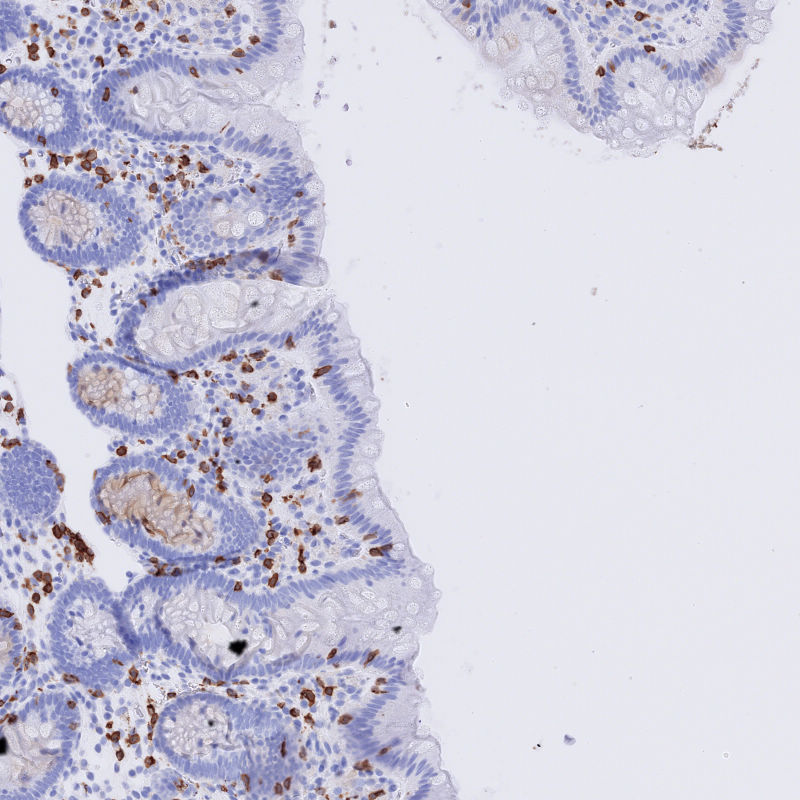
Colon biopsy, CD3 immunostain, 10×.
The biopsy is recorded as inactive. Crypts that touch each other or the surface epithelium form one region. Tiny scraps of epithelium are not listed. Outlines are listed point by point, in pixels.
Epithelium:
0,72 1,126 32,146 70,152 78,146 84,130 83,112 64,81 28,66
0,0 0,51 9,51 27,36 27,17 14,0
250,0 255,24 244,45 223,55 153,52 110,71 92,93 94,115 114,132 153,146 207,145 260,169 170,211 181,245 240,252 192,260 160,279 123,315 111,350 84,352 65,380 93,427 159,440 196,419 196,396 180,380 255,347 303,351 336,431 334,521 365,552 337,570 248,589 212,567 259,543 257,517 163,456 126,453 94,473 94,516 107,536 174,568 121,592 99,577 75,580 47,615 48,651 58,675 97,696 117,689 145,656 162,655 219,685 356,667 375,677 365,701 341,721 355,762 405,782 404,799 459,799 441,768 438,739 419,727 425,689 412,666 415,632 433,628 441,592 415,559 375,471 382,431 371,364 334,294 313,306 282,301 288,284 320,287 329,276 320,255 324,188 303,150 301,124 274,110 274,98 262,101 296,80 304,27 296,0; excluding 205,623 222,623 228,629 233,639 231,641 228,641 225,645 219,645 210,642 207,635 202,639 201,637 203,634 203,630 205,629
425,0 501,71 504,98 522,96 519,107 531,105 537,119 554,112 634,157 678,133 686,145 705,142 692,136 696,112 727,67 763,41 774,9 770,0 714,0 714,30 696,53 629,45 593,70 567,17 544,0
622,0 648,16 659,18 680,13 701,3 701,0
30,181 18,219 30,248 47,261 111,271 130,263 144,245 148,228 134,198 90,177 51,174
25,439 0,457 0,503 22,517 34,519 58,509 66,477 53,453 41,443
319,437 305,420 283,429 246,430 226,444 226,463 243,482 277,487 298,478 318,458
0,600 0,699 23,666 26,653 24,625 15,609
74,699 48,692 2,723 0,799 44,799 62,777 81,726
156,716 155,749 194,781 268,797 290,789 301,769 297,737 264,703 199,690 179,695
Epithelium makes up about 65% of the tissue, in 11 regions, 8 cut by the border.